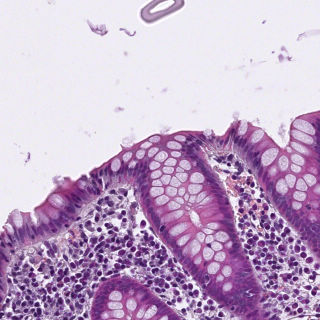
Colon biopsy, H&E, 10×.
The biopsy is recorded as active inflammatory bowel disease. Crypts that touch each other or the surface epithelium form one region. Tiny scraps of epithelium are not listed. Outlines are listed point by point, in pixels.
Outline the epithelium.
(319, 110) (292, 122) (283, 147) (258, 126) (238, 120) (221, 135) (203, 130) (154, 134) (77, 179) (65, 178) (32, 212) (15, 211) (0, 232) (0, 308) (7, 267) (17, 251) (60, 234) (107, 190) (129, 187) (156, 233) (209, 296) (239, 319) (269, 319) (231, 202) (207, 152) (241, 157) (319, 261)
(91, 309) (91, 319) (183, 319) (146, 286) (127, 276) (113, 277) (103, 284)
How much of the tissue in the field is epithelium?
About 50%.